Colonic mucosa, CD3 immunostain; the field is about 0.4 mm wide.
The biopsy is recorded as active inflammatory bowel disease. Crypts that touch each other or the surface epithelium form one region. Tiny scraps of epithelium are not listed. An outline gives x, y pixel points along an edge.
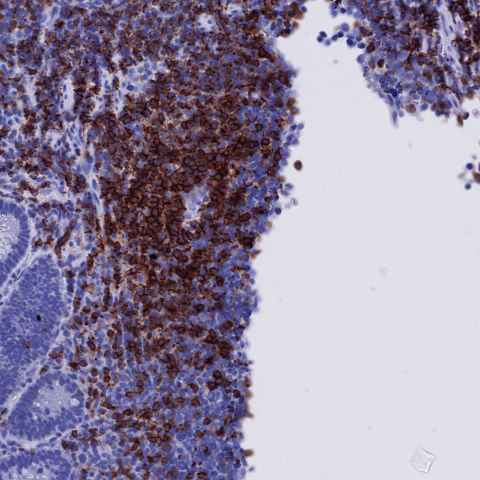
Epithelium:
0,198 0,288 26,255 31,238 26,213 17,204
49,257 24,273 0,316 0,408 25,370 48,351 65,312 62,278
70,376 50,372 35,381 12,411 11,433 25,441 37,441 77,425 84,414 85,395
72,466 58,450 31,450 0,460 0,479 72,479
Epithelium makes up about 10% of the tissue, in 4 regions, 3 cut by the border.